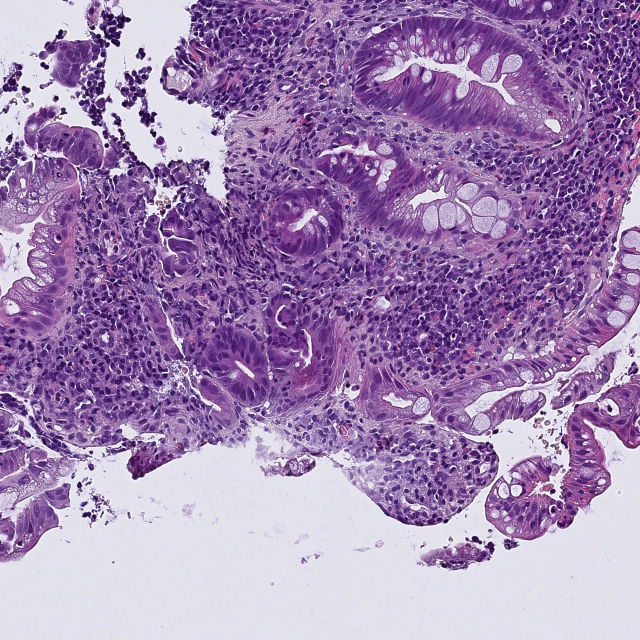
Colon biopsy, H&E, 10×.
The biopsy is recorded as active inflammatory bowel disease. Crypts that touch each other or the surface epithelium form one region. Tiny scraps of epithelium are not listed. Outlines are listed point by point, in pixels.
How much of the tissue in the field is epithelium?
About 35%.
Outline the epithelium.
49,109 29,118 24,139 31,148 59,157 31,161 0,185 0,214 11,202 21,209 36,210 29,219 34,223 27,257 31,274 16,281 5,293 0,279 0,321 32,335 54,326 66,302 72,271 73,224 80,189 73,181 73,166 104,173 115,167 121,153 115,142 106,149 88,128 52,122 53,113
89,41 62,39 45,48 40,58 54,53 56,63 53,76 61,84 72,87 79,81 85,66 99,53 98,48
355,55 354,92 369,109 443,132 486,129 530,143 558,142 571,127 560,82 534,52 492,26 408,18 371,36; excluding 409,61 412,58 423,58 431,60 440,65 465,65 469,71 480,77 483,75 486,66 491,61 494,61 495,69 492,74 492,79 495,82 500,81 503,84 508,94 515,101 515,103 512,104 508,102 504,96 495,88 484,85 476,80 468,81 466,83 466,90 461,93 460,87 462,80 458,76 446,71 427,67 424,64 416,61 412,63
471,0 481,10 502,20 543,20 545,22 555,21 569,10 573,1
154,215 145,223 144,237 151,243 158,243 165,239 171,253 163,261 164,269 172,276 185,275 193,264 196,255 195,234 188,223 176,212 166,217
327,189 291,189 277,200 268,221 268,234 275,246 303,259 324,252 339,239 346,223 343,207
314,161 351,191 360,222 406,242 491,246 510,237 523,215 516,199 452,163 418,169 381,133 340,134
639,227 620,233 609,281 580,319 562,335 556,349 538,356 512,358 431,392 406,383 386,367 374,367 362,377 360,404 373,421 386,429 392,426 407,429 431,416 453,430 481,436 505,420 529,420 541,410 546,399 540,395 526,400 523,386 542,385 575,369 592,348 601,347 615,337 635,314 639,305 639,270 629,266 627,259 639,255 636,246; excluding 511,389 509,393 495,401 489,408 478,410 474,416 471,416 466,411 467,407 474,404 482,395 486,393 500,392 509,388
150,300 146,304 145,312 154,335 163,350 171,358 177,361 182,359 184,356 183,351 172,335 163,305 157,300
328,316 278,297 265,313 271,331 266,346 234,326 219,329 202,354 204,367 217,380 198,383 215,406 214,420 227,429 234,423 227,393 246,405 268,404 283,415 310,405 335,385 342,367 337,331
615,352 605,354 592,371 581,371 561,384 559,394 550,402 553,410 560,413 570,404 601,395 595,402 578,408 568,421 569,464 560,497 535,493 558,471 551,459 541,456 517,463 509,471 508,480 502,477 492,487 485,502 485,516 507,537 531,541 552,526 564,529 580,508 610,486 606,456 595,436 596,428 612,432 628,446 639,443 639,378 601,392 615,368
72,455 63,452 58,459 50,458 45,451 25,445 0,452 1,563 25,555 58,525 56,511 68,506 71,489 68,483 58,483 74,470
495,545 489,542 482,550 467,543 458,547 455,552 446,547 427,557 425,561 431,566 439,561 443,568 453,571 466,569 471,563 490,560 495,551